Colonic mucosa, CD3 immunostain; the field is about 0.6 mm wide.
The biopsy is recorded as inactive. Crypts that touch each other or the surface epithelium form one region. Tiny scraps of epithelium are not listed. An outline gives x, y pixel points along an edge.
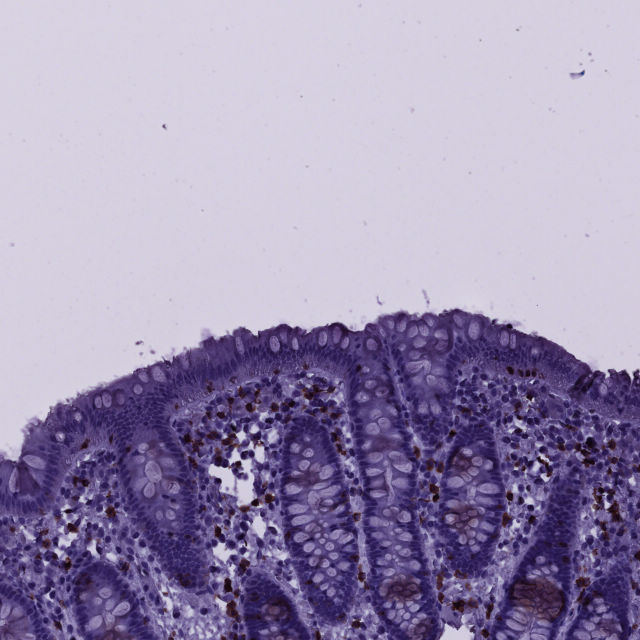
Epithelium:
(639, 369) (632, 375) (592, 370) (553, 342) (459, 310) (390, 314) (362, 331) (333, 324) (306, 333) (280, 325) (253, 335) (241, 328) (231, 336) (210, 336) (197, 349) (141, 368) (57, 406) (43, 422) (32, 422) (19, 458) (0, 454) (0, 515) (47, 513) (67, 467) (83, 452) (106, 448) (117, 458) (126, 511) (178, 588) (200, 593) (209, 576) (209, 555) (201, 535) (196, 481) (172, 428) (175, 414) (223, 386) (317, 367) (338, 377) (346, 391) (362, 481) (361, 525) (373, 608) (395, 639) (438, 639) (439, 613) (416, 507) (419, 466) (391, 365) (400, 375) (414, 429) (425, 445) (436, 445) (447, 433) (458, 372) (466, 363) (549, 383) (597, 414) (639, 425)
(300, 415) (279, 450) (281, 526) (311, 608) (327, 625) (339, 625) (358, 589) (357, 530) (337, 450) (316, 419)
(481, 422) (456, 439) (440, 481) (437, 531) (446, 545) (448, 564) (461, 577) (488, 565) (507, 509) (497, 444)
(574, 455) (555, 474) (543, 520) (486, 639) (557, 639) (570, 607) (573, 552) (587, 490) (585, 466)
(0, 581) (0, 639) (56, 639) (29, 599)
(84, 566) (71, 591) (73, 614) (84, 639) (161, 639) (151, 617) (141, 610) (112, 564) (93, 559)
(251, 572) (244, 580) (242, 600) (248, 639) (312, 639) (287, 593) (265, 572)
(628, 568) (614, 567) (593, 584) (581, 602) (565, 639) (630, 638) (631, 572)
Epithelium makes up about 55% of the tissue, in 8 regions, 6 cut by the border.